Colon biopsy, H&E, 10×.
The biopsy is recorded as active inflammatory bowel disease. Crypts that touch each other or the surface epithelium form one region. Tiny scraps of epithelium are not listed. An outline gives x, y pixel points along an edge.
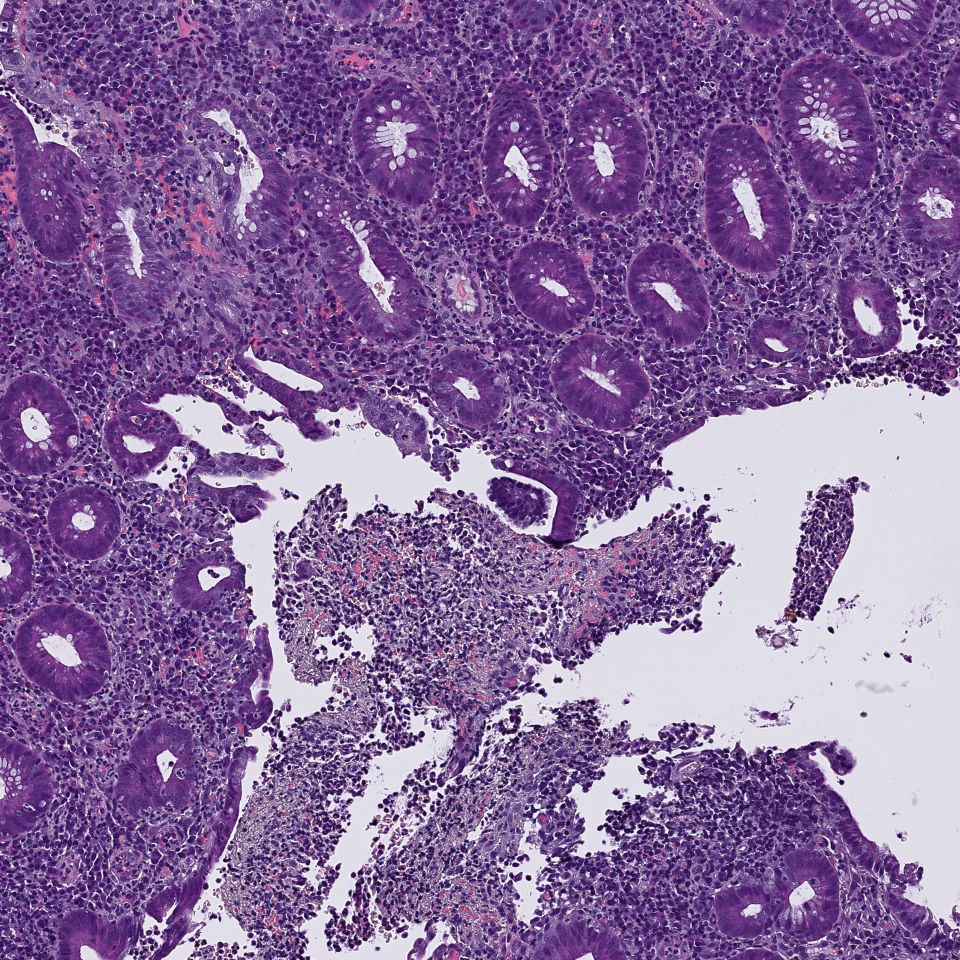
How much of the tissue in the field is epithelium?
About 30%.
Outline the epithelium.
(6, 0) (0, 15) (0, 57) (8, 80) (49, 108) (79, 149) (77, 154) (55, 142) (40, 142) (29, 118) (0, 94) (0, 120) (14, 148) (14, 186) (24, 226) (46, 257) (72, 257) (84, 241) (74, 184) (88, 189) (98, 213) (102, 263) (112, 297) (125, 316) (153, 323) (163, 316) (178, 286) (172, 260) (147, 227) (137, 199) (109, 167) (86, 112) (24, 57) (18, 26) (29, 0)
(196, 104) (189, 120) (201, 158) (212, 172) (217, 240) (224, 249) (244, 258) (279, 244) (292, 226) (289, 199) (294, 192) (316, 234) (325, 273) (359, 331) (382, 344) (412, 339) (421, 329) (428, 298) (370, 208) (317, 171) (293, 181) (264, 136) (226, 95) (215, 93); excluding (360, 240) (366, 245) (369, 257) (386, 281) (393, 280) (393, 289) (388, 298) (388, 302) (393, 310) (390, 313) (385, 313) (372, 291) (358, 274) (359, 266) (365, 260) (365, 252) (359, 243); excluding (210, 112) (226, 113) (234, 126) (244, 133) (262, 172) (262, 179) (258, 187) (250, 194) (250, 198) (244, 204) (242, 211) (239, 209) (242, 195) (240, 172) (243, 166) (243, 158) (239, 152) (240, 142) (209, 116)
(322, 0) (333, 13) (338, 17) (349, 22) (362, 18) (380, 1) (380, 0)
(388, 77) (360, 103) (353, 122) (356, 157) (378, 192) (416, 207) (433, 192) (438, 128) (426, 102)
(506, 82) (492, 98) (483, 157) (485, 188) (501, 216) (524, 227) (545, 209) (553, 179) (552, 157) (526, 87); excluding (513, 147) (516, 147) (526, 162) (528, 172) (527, 185) (518, 176) (515, 167) (509, 166) (505, 163) (506, 157)
(504, 0) (514, 23) (533, 34) (550, 26) (569, 3) (569, 0)
(598, 89) (586, 95) (570, 114) (567, 179) (576, 202) (594, 215) (629, 214) (639, 206) (647, 163) (645, 134) (622, 100); excluding (596, 143) (604, 144) (610, 152) (610, 157) (613, 164) (613, 171) (609, 175) (603, 175) (598, 167) (597, 158) (595, 155)
(727, 124) (713, 135) (707, 151) (706, 230) (723, 258) (763, 274) (780, 265) (791, 245) (785, 187) (757, 131); excluding (741, 182) (747, 183) (754, 194) (755, 203) (761, 219) (762, 232) (760, 237) (753, 234) (754, 229) (750, 225) (744, 207) (735, 193) (735, 189)
(711, 0) (722, 13) (763, 36) (783, 26) (790, 0)
(813, 57) (783, 83) (782, 129) (809, 192) (839, 203) (868, 184) (876, 131) (856, 77) (832, 59)
(833, 0) (851, 37) (882, 57) (891, 58) (913, 48) (933, 21) (935, 0)
(959, 50) (946, 74) (938, 104) (930, 119) (930, 132) (935, 141) (959, 158)
(536, 241) (526, 246) (512, 263) (509, 285) (524, 313) (560, 333) (576, 327) (588, 315) (595, 300) (594, 288) (577, 255) (557, 243)
(654, 244) (630, 269) (629, 297) (645, 324) (665, 340) (683, 346) (693, 342) (706, 326) (706, 292) (694, 265) (680, 249)
(850, 252) (836, 298) (842, 330) (857, 354) (874, 357) (901, 339) (900, 311) (891, 287); excluding (857, 300) (861, 300) (864, 305) (871, 309) (877, 316) (881, 327) (878, 333) (872, 334) (862, 327) (854, 309) (854, 303)
(932, 151) (912, 167) (900, 205) (904, 237) (928, 258) (959, 250) (959, 167)
(26, 375) (7, 389) (0, 402) (0, 445) (13, 468) (38, 475) (64, 465) (76, 453) (79, 426) (71, 408) (49, 381); excluding (26, 410) (35, 409) (45, 419) (49, 434) (44, 439) (35, 441) (25, 432) (22, 422) (22, 414)
(104, 431) (115, 464) (132, 478) (150, 473) (174, 448) (190, 452) (195, 459) (185, 476) (186, 494) (227, 508) (243, 523) (259, 516) (276, 496) (255, 483) (214, 487) (204, 483) (201, 475) (252, 479) (282, 469) (284, 450) (264, 432) (261, 419) (289, 420) (306, 439) (321, 441) (331, 432) (316, 419) (319, 410) (334, 413) (360, 407) (370, 425) (391, 438) (403, 457) (419, 456) (447, 481) (458, 469) (453, 452) (467, 445) (447, 429) (446, 443) (440, 445) (434, 438) (430, 444) (425, 421) (406, 404) (383, 400) (284, 350) (248, 343) (231, 350) (233, 363) (285, 412) (245, 411) (199, 380) (184, 385) (161, 382) (126, 399); excluding (151, 405) (157, 403) (165, 395) (199, 397) (208, 403) (216, 404) (228, 420) (226, 424) (222, 425) (222, 430) (232, 435) (235, 425) (242, 426) (243, 433) (240, 434) (237, 430) (237, 434) (246, 444) (251, 444) (252, 448) (258, 447) (260, 456) (226, 451) (212, 453) (209, 448) (184, 434) (168, 414) (154, 409); excluding (257, 362) (272, 362) (282, 365) (287, 369) (318, 382) (322, 386) (322, 388) (318, 391) (315, 391) (312, 389) (301, 389) (299, 387) (292, 387) (263, 371)
(457, 349) (434, 371) (430, 382) (433, 397) (443, 410) (470, 426) (490, 425) (503, 410) (504, 385) (474, 353)
(454, 262) (443, 272) (441, 299) (464, 320) (476, 320) (482, 311) (482, 295) (477, 279) (464, 264)
(571, 342) (553, 368) (553, 382) (563, 403) (603, 429) (629, 426) (649, 392) (642, 369) (599, 336)
(749, 333) (749, 343) (755, 353) (775, 363) (797, 357) (805, 350) (805, 335) (796, 324) (786, 319) (763, 317)
(82, 486) (61, 495) (52, 504) (49, 530) (62, 550) (87, 561) (103, 556) (119, 535) (120, 511) (106, 493)
(487, 482) (488, 498) (495, 502) (512, 523) (525, 529) (545, 522) (551, 501) (544, 490) (507, 476) (495, 477)
(492, 458) (490, 462) (494, 468) (535, 480) (545, 485) (557, 496) (551, 531) (544, 537) (544, 540) (555, 548) (568, 543) (575, 530) (580, 503) (580, 492) (577, 487) (550, 470) (543, 468) (539, 463) (518, 458)
(0, 526) (0, 562) (10, 569) (7, 574) (0, 576) (0, 606) (19, 602) (31, 590) (33, 558) (29, 547) (18, 534)
(39, 610) (18, 631) (15, 650) (22, 669) (32, 681) (60, 699) (91, 696) (103, 685) (111, 666) (103, 630) (91, 616) (73, 606) (49, 605); excluding (43, 640) (51, 636) (58, 636) (66, 640) (75, 650) (80, 662) (75, 665) (64, 664) (47, 650) (43, 644)
(243, 564) (224, 551) (195, 553) (183, 559) (173, 584) (176, 601) (188, 610) (206, 611) (231, 590) (244, 589); excluding (197, 577) (199, 571) (207, 566) (225, 566) (230, 569) (230, 574) (221, 579) (208, 590) (202, 589)
(265, 625) (256, 628) (255, 647) (233, 687) (230, 701) (234, 720) (248, 731) (266, 723) (274, 708) (274, 701) (270, 696) (274, 656)
(0, 734) (0, 778) (5, 785) (0, 798) (3, 840) (27, 831) (46, 814) (53, 786) (48, 769) (34, 752)
(189, 729) (158, 721) (139, 734) (118, 769) (115, 790) (118, 801) (132, 814) (186, 806) (197, 776) (196, 743)
(252, 746) (238, 748) (233, 754) (227, 772) (224, 799) (210, 829) (210, 851) (200, 867) (187, 880) (154, 897) (146, 907) (148, 915) (167, 926) (161, 936) (163, 943) (148, 959) (165, 958) (188, 932) (191, 914) (207, 888) (209, 874) (237, 823) (243, 795) (242, 781) (248, 763) (257, 755) (257, 750)
(793, 752) (795, 767) (813, 795) (830, 811) (856, 862) (886, 880) (885, 899) (893, 914) (921, 942) (944, 953) (957, 954) (959, 929) (946, 923) (939, 925) (927, 908) (907, 896) (907, 889) (917, 886) (922, 880) (923, 867) (912, 862) (902, 865) (894, 855) (866, 836) (843, 798) (825, 783) (825, 777) (813, 759) (819, 751) (829, 760) (833, 772) (844, 776) (850, 774) (856, 765) (852, 753) (837, 740) (814, 741)
(835, 868) (812, 845) (777, 864) (770, 883) (722, 891) (714, 903) (718, 925) (740, 938) (780, 930) (799, 939) (819, 939) (832, 929) (840, 912)
(58, 931) (58, 959) (83, 959) (83, 947) (92, 950) (98, 959) (124, 959) (126, 950) (136, 942) (142, 930) (140, 922) (132, 917) (108, 921) (84, 910) (69, 914)
(532, 959) (579, 959) (588, 954) (593, 959) (626, 958) (610, 932) (586, 921) (559, 923) (547, 934)